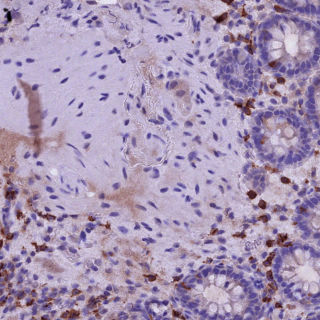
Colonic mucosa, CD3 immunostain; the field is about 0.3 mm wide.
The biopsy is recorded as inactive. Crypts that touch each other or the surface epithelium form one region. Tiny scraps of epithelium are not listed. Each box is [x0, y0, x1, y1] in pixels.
Epithelium:
[217, 50, 261, 94]
[251, 108, 316, 172]
[258, 0, 319, 78]
[306, 75, 319, 133]
[271, 193, 319, 308]
[176, 265, 262, 319]
Epithelium makes up about 15% of the tissue, in 6 regions, 4 cut by the border.